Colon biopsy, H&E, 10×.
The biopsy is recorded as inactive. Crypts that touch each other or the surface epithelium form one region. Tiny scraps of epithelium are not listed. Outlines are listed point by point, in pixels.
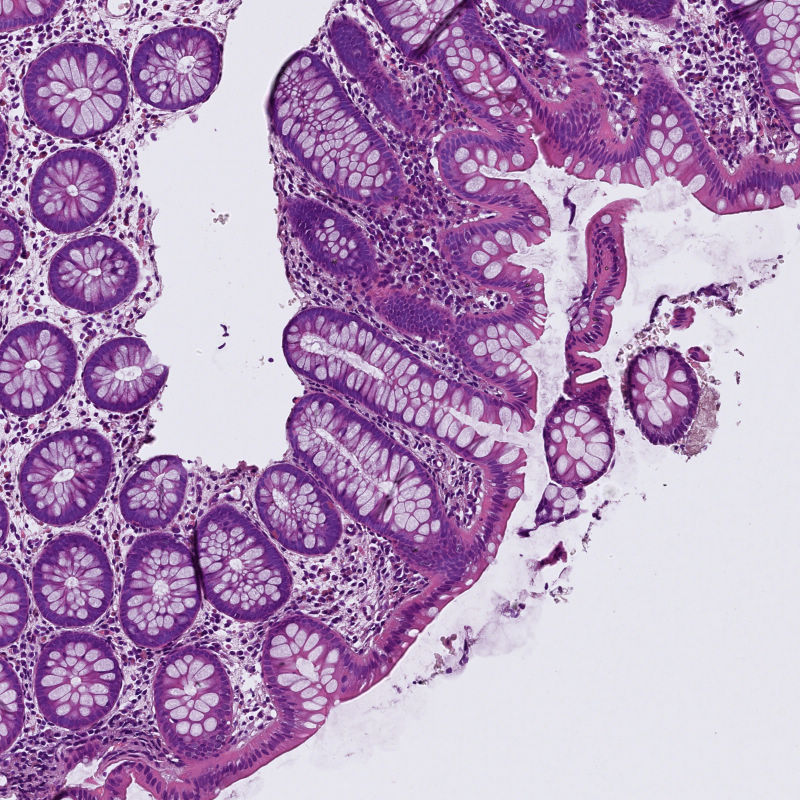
Epithelium:
0,33 51,21 66,0 0,0
223,49 203,28 165,29 140,45 128,75 105,47 66,42 30,66 23,82 25,109 53,136 90,140 121,121 129,104 130,80 142,102 164,112 204,103 221,80
799,0 723,0 756,57 762,84 796,149 788,161 752,156 734,170 716,156 690,105 658,68 646,74 632,129 621,139 593,76 580,75 562,101 544,99 484,28 478,0 364,0 410,61 435,66 458,102 486,128 447,134 436,156 442,180 454,193 497,214 445,231 440,247 459,274 506,293 510,302 500,311 456,315 404,289 376,289 376,250 350,219 299,198 284,206 288,220 318,266 338,278 358,280 371,293 379,318 404,334 446,344 504,395 445,375 363,319 332,307 307,307 296,314 282,334 282,350 296,374 476,464 484,473 477,519 469,529 460,528 445,512 425,464 375,424 329,395 301,397 286,423 286,435 312,474 290,463 267,468 254,491 260,518 287,549 320,557 335,548 343,532 333,497 424,573 428,588 392,616 366,652 354,651 337,631 310,616 288,616 268,632 261,658 275,717 239,747 233,736 234,692 224,665 198,645 170,654 154,678 153,699 160,732 184,772 169,780 146,762 127,759 104,784 67,787 50,799 127,799 133,783 154,799 215,799 311,738 337,703 367,692 389,675 442,610 481,578 523,496 526,476 521,469 528,457 523,447 490,441 459,416 500,427 517,422 522,433 534,428 539,380 524,351 542,336 549,313 544,277 514,262 517,240 529,247 541,244 552,221 531,187 509,175 528,170 542,155 550,166 583,180 640,187 647,175 651,183 670,177 686,188 698,182 693,196 721,216 772,210 799,199
295,53 270,90 272,132 303,169 371,213 395,203 406,183 394,153 314,53
338,19 331,26 329,38 339,60 389,122 402,131 415,131 422,123 422,115 386,73 363,27 347,17
493,0 518,21 541,30 553,49 564,56 577,58 586,52 588,0
615,0 619,6 631,14 658,25 672,23 672,14 677,0
0,207 0,277 15,264 25,244 15,218
93,150 68,148 41,165 30,185 34,216 57,234 92,226 114,202 118,186 114,169
105,235 70,242 52,259 48,286 64,306 95,315 123,303 138,284 140,268 132,252
627,200 606,206 591,219 585,230 588,280 579,301 570,308 565,341 568,377 563,395 546,417 542,429 544,459 550,473 550,482 536,509 536,521 542,525 558,525 577,516 579,508 569,508 568,503 582,499 585,488 608,471 614,458 609,381 605,376 584,382 577,379 601,368 600,362 591,355 606,344 613,321 612,311 627,284 623,226 630,206
47,321 15,328 0,347 0,404 17,416 28,418 50,409 75,381 79,361 74,342
138,337 108,341 91,355 83,384 96,407 126,414 152,402 165,385 168,368 153,361 150,348
648,346 628,363 622,394 641,433 654,445 671,446 697,418 702,391 679,351
690,307 680,307 675,310 674,317 671,322 671,326 674,330 681,331 688,329 693,323 694,312
91,429 58,431 38,442 22,463 21,498 39,521 55,527 79,522 104,495 115,458 108,441
286,561 245,514 229,505 213,508 187,544 164,533 145,535 126,559 119,602 123,630 139,646 158,648 184,634 205,599 242,623 267,619 292,591
174,455 158,455 149,459 123,486 119,495 120,509 131,523 156,530 166,526 178,514 188,489 189,476 182,461
0,563 0,649 21,636 30,615 30,598 24,580 15,568
69,533 39,557 32,573 33,594 44,618 59,627 92,624 109,608 115,580 103,548 87,535
88,632 63,632 54,638 35,669 42,713 73,731 93,726 112,710 124,679 110,646
1,658 0,755 11,746 21,733 26,716 23,686 7,662
107,746 102,741 97,741 77,748 66,760 64,769 70,772 79,764 87,767 90,766 94,761 100,760 108,751
Epithelium makes up about 60% of the tissue, in 23 regions, 8 cut by the border.